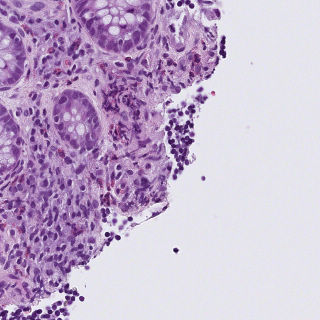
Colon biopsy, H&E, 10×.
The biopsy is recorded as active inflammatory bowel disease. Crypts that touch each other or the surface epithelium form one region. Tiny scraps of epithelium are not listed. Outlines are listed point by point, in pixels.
Epithelium:
(1, 103) (0, 185) (14, 174) (21, 165) (23, 152) (22, 131) (12, 114)
(0, 20) (0, 90) (3, 90) (21, 79) (26, 67) (27, 53) (16, 30)
(67, 90) (54, 100) (54, 126) (66, 144) (86, 152) (99, 142) (103, 126) (91, 100) (79, 90)
(71, 0) (90, 37) (106, 51) (126, 54) (148, 37) (153, 0)
Epithelium makes up about 15% of the tissue, in 4 regions, 3 cut by the border.